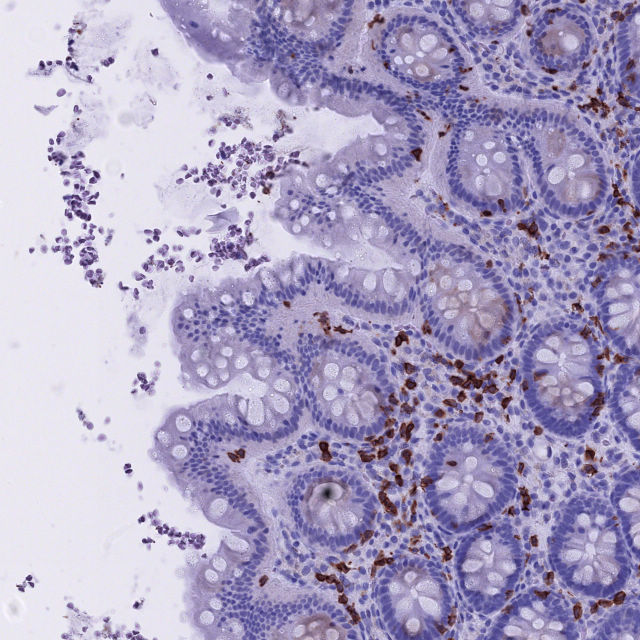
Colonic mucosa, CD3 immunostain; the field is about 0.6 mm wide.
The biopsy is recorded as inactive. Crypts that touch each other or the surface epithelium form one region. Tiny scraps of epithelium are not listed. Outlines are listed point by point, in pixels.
Epithelium:
160,0 196,51 244,84 267,80 288,106 368,116 381,128 280,179 273,217 330,257 300,254 177,295 169,324 181,369 214,395 173,408 153,435 172,483 225,532 187,573 186,612 202,639 361,639 330,596 267,573 273,524 232,452 278,444 304,422 354,441 390,424 396,385 382,357 359,337 304,321 322,306 413,322 468,361 511,342 516,301 502,275 410,199 426,172 468,209 508,215 526,196 525,157 543,202 577,218 603,204 606,162 568,109 487,92 448,31 422,13 386,16 360,62 364,0; excluding 353,256 363,245 368,245 384,256 384,264 381,267 365,266 355,262 353,260
449,0 462,23 481,39 511,34 522,15 522,0
566,5 546,9 528,31 530,61 552,74 574,72 588,59 594,41 585,17
639,4 630,7 621,15 616,31 621,81 639,98
611,255 595,272 591,294 606,337 619,351 639,359 639,257
561,316 544,322 522,351 521,388 540,424 574,438 589,429 601,408 603,360 588,329
621,369 616,375 610,410 618,426 639,451 639,365
281,484 277,504 312,544 336,550 360,541 374,527 376,497 354,472 316,466
456,425 431,444 422,484 433,517 447,529 463,532 490,520 512,500 517,469 496,436 476,426
639,468 616,482 611,507 597,497 581,494 561,510 548,541 548,555 564,584 574,592 605,597 627,583 631,562 626,551 629,549 639,560
393,559 384,566 375,590 385,628 395,639 440,639 454,615 445,576 437,564 422,557
506,523 466,536 455,556 454,569 462,592 474,608 484,613 500,609 511,597 525,563 521,539 515,528
577,628 559,598 547,590 533,589 505,609 488,639 577,639
639,609 623,607 614,611 600,625 592,639 639,639
Epithelium makes up about 55% of the tissue, in 14 regions, 9 cut by the border.